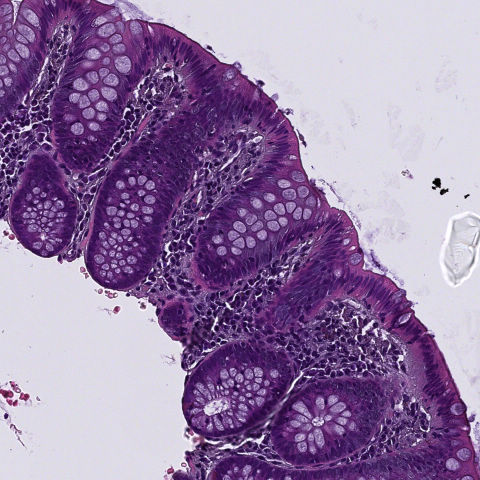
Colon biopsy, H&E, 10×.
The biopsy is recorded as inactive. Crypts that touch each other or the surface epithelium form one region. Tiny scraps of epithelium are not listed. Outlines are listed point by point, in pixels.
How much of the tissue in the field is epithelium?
About 65%.
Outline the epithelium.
0,0 0,123 38,77 52,32 59,25 70,28 72,41 51,113 56,150 73,171 88,171 117,135 127,100 151,69 171,69 188,88 187,102 160,131 134,144 100,188 85,254 87,270 98,284 123,291 148,274 161,251 170,215 193,179 197,147 207,137 246,128 261,138 262,158 200,233 194,256 197,278 212,287 228,287 289,248 311,241 308,261 268,306 269,317 282,326 299,324 327,301 350,298 370,310 405,348 409,376 430,415 430,432 418,445 376,460 318,470 277,467 249,455 234,455 218,464 211,479 479,479 468,409 443,354 404,290 367,265 348,215 332,206 308,177 297,135 274,100 237,67 223,63 186,35 160,23 126,18 113,3
38,154 28,164 11,203 10,222 26,249 50,258 70,244 79,209 56,162 47,154
182,303 170,303 158,315 158,322 161,327 165,329 172,329 184,325 187,322 188,313 186,307
284,353 253,341 217,350 185,385 182,411 190,428 206,439 222,440 263,422 294,377
388,381 327,378 310,383 276,415 271,428 276,451 284,460 301,466 318,465 357,451 378,430 395,399